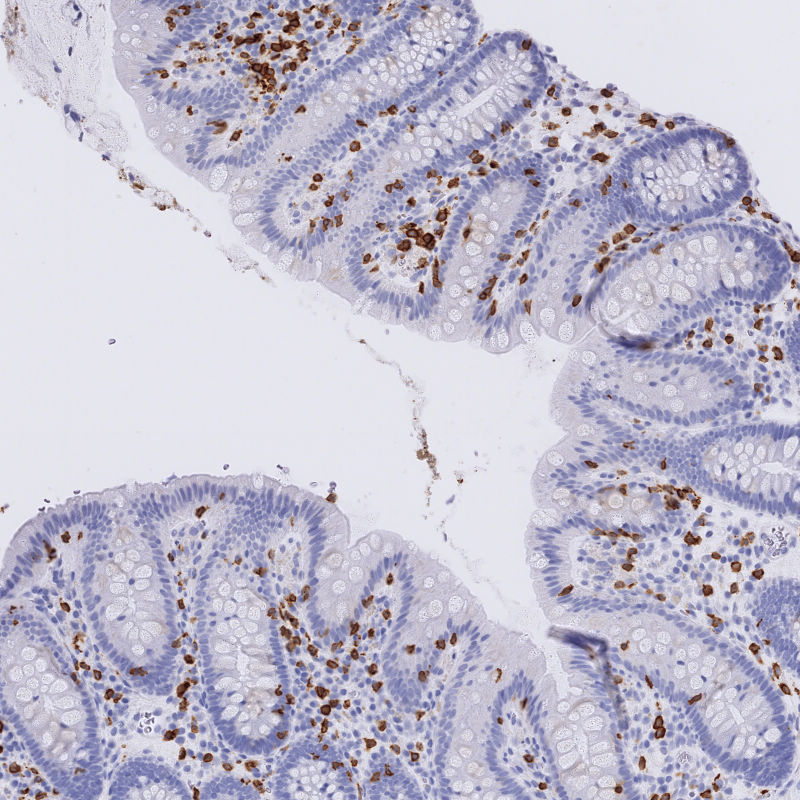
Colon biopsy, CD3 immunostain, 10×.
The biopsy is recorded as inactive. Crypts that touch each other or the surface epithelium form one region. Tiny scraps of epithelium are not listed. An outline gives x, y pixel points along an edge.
Epithelium makes up about 70% of the tissue, in 8 regions, 8 cut by the border.
Epithelium:
109,0 115,76 146,136 188,176 227,194 233,225 275,265 428,338 479,340 495,355 528,345 523,333 572,346 549,400 565,434 531,477 537,509 525,553 551,623 545,635 559,645 568,686 581,692 560,698 544,651 488,619 430,552 378,529 351,545 350,519 330,498 259,473 124,483 28,519 2,559 0,712 64,799 104,792 100,704 47,619 16,604 17,595 60,549 75,548 95,650 143,694 167,697 182,648 170,531 208,513 218,521 196,576 191,622 206,710 238,754 268,757 292,731 293,676 271,565 276,544 297,534 307,564 300,600 327,649 360,632 382,587 396,594 381,674 399,706 421,704 450,654 433,758 439,799 534,799 504,756 509,726 520,718 538,740 558,799 644,799 619,669 679,709 722,772 761,789 786,783 798,737 777,682 743,648 630,590 586,590 571,575 575,537 646,541 687,523 684,505 645,475 758,517 799,520 799,422 688,434 743,411 752,385 722,358 662,348 729,303 768,304 790,283 792,263 776,239 718,220 753,182 735,138 695,126 627,148 574,188 536,239 528,235 554,161 537,151 512,157 471,187 429,280 409,288 384,278 376,239 430,183 538,108 550,70 530,35 506,31 471,54 481,27 472,0 411,0 287,95 249,138 230,144 232,125 253,101 249,82 172,79 171,67 232,12 265,15 293,0; excluding 669,229 667,234 658,239 647,239 642,245 608,267 598,264 598,260 609,249 613,238 623,230 651,226; excluding 406,108 407,111 402,118 393,121 379,138 357,153 350,168 344,174 341,181 334,185 326,196 322,206 322,213 315,218 306,229 291,228 284,215 284,207 287,199 293,193 302,191 311,183 319,179 336,157 363,135 378,120 396,114 403,108
338,5 342,15 352,21 360,21 376,16 393,0 339,0
788,327 786,331 786,339 784,343 784,347 791,365 794,370 799,373 799,318
778,578 756,593 753,615 766,645 799,679 799,583
109,791 110,799 193,799 177,773 153,756 137,757 120,767
276,772 276,799 360,799 342,756 318,738 297,742
373,755 365,783 368,799 427,799 402,763 384,751
197,799 262,799 251,783 228,773 214,776 202,787